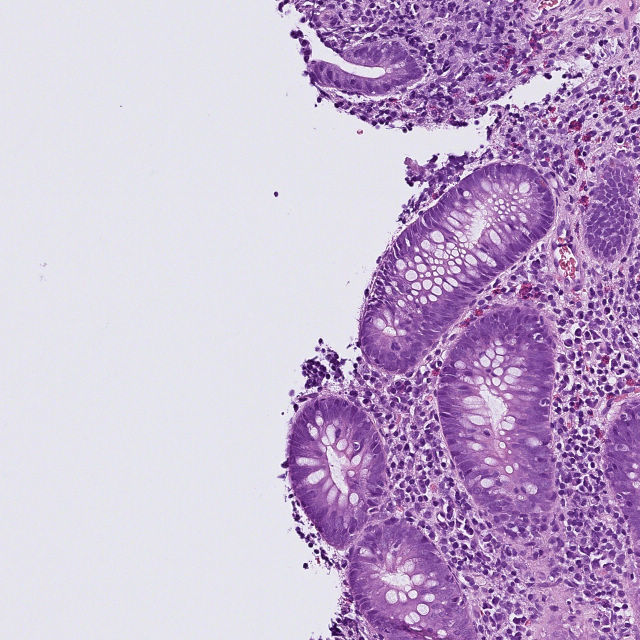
Colonic mucosa, H&E; the field is about 0.6 mm wide.
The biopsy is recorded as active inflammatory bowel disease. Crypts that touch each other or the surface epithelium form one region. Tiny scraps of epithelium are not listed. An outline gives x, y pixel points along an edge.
Epithelium makes up about 40% of the tissue, in 6 regions, 3 cut by the border.
Epithelium:
422,72 416,60 400,46 378,43 357,46 342,55 345,62 355,66 382,68 384,72 378,76 359,75 326,61 312,63 308,75 313,83 325,88 380,97 411,85
538,172 520,163 481,167 397,238 360,321 371,363 393,374 416,366 485,286 548,234 557,209
619,159 609,161 597,178 584,220 583,244 594,259 607,264 624,253 630,240 638,186 634,169
514,304 461,334 437,391 442,430 463,484 500,521 545,517 556,500 555,337 536,309; excluding 483,386 485,386 493,396 501,399 506,406 506,412 501,416 496,426 493,425 491,421 491,416 489,414 489,407 480,394 481,388
309,403 288,439 291,487 323,539 346,552 362,615 387,639 479,639 458,583 419,529 389,520 355,541 384,494 387,454 360,407 336,396; excluding 329,448 331,448 339,457 344,457 346,459 346,462 341,466 340,470 343,476 343,481 348,488 348,491 346,493 342,492 332,477 332,466 329,462 327,455 327,451
638,397 625,403 611,422 608,436 605,441 603,468 614,496 620,504 620,508 629,523 629,528 633,537 633,548 637,571 636,581 631,587 631,598 638,618 639,626